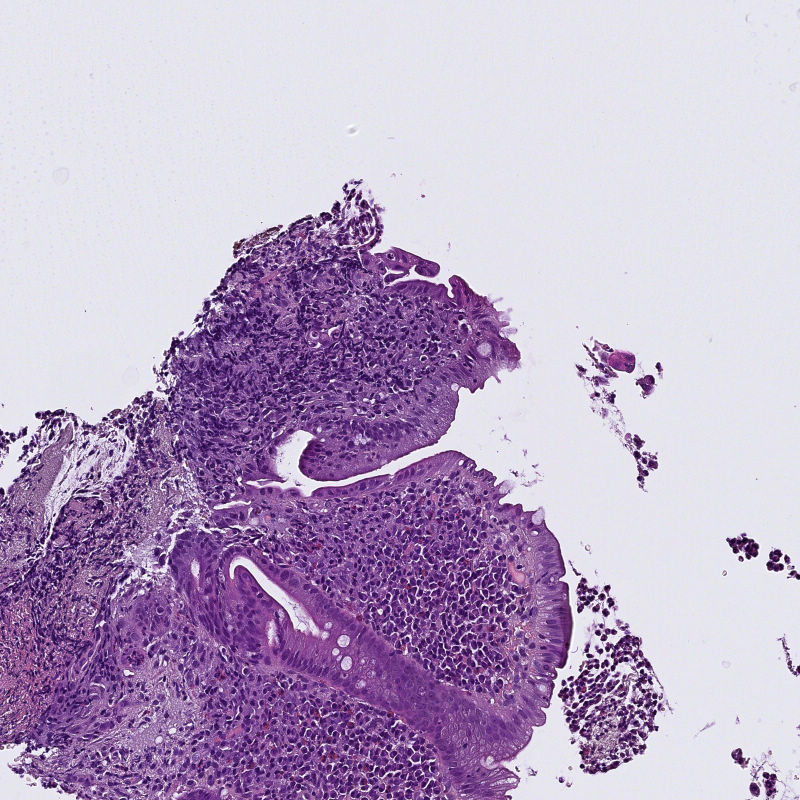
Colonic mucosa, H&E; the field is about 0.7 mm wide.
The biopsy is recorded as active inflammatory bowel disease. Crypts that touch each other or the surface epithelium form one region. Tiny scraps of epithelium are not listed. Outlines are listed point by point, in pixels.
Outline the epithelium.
375,204 370,210 375,219 376,233 367,244 358,247 361,265 385,289 462,309 472,327 472,335 458,357 426,380 400,418 369,420 328,412 271,437 266,443 265,453 252,459 242,472 242,488 251,497 275,501 305,497 296,487 282,489 270,484 272,481 283,482 277,471 279,450 291,441 297,430 313,435 298,465 306,477 317,481 338,481 367,473 412,451 437,444 455,420 460,389 473,392 482,388 491,377 499,383 498,372 503,369 511,371 521,360 518,348 505,336 506,323 501,314 464,279 454,275 448,280 453,294 449,296 442,283 401,279 409,274 412,267 420,275 434,277 441,268 437,263 419,256 400,256 398,247 371,253 372,247 380,241 383,228 377,215 382,209
178,537 169,570 211,637 253,653 258,662 324,681 399,714 437,748 458,799 512,799 508,792 516,786 515,777 505,764 530,743 534,728 545,723 574,626 569,585 560,579 566,573 541,506 524,510 522,504 501,503 513,485 498,482 455,450 394,474 312,492 316,498 334,500 421,478 466,478 496,513 525,532 539,595 531,675 509,706 474,701 436,681 306,578 254,549 234,546 223,552 209,534 196,529; excluding 231,565 240,558 245,558 249,560 268,580 276,585 289,598 292,607 295,610 299,611 298,616 299,621 302,622 306,626 306,628 304,630 301,630 294,626 288,611 258,582 254,575 246,567 240,564 232,569
256,506 253,504 236,504 218,510 213,518 217,525 221,528 236,525 247,525 249,522 255,519 257,512
149,593 136,600 128,622 143,636 156,637 169,630 171,611 167,600 156,593
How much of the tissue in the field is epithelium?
About 20%.